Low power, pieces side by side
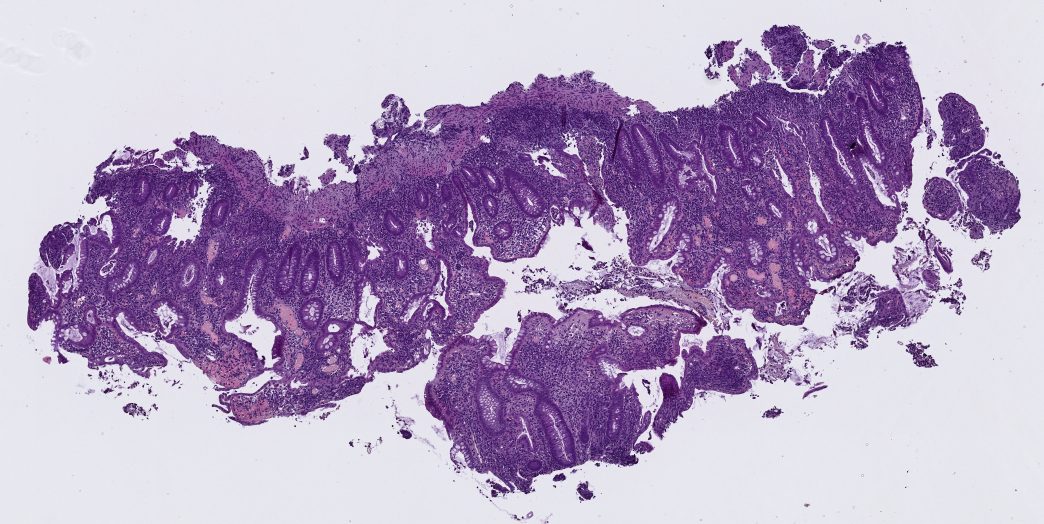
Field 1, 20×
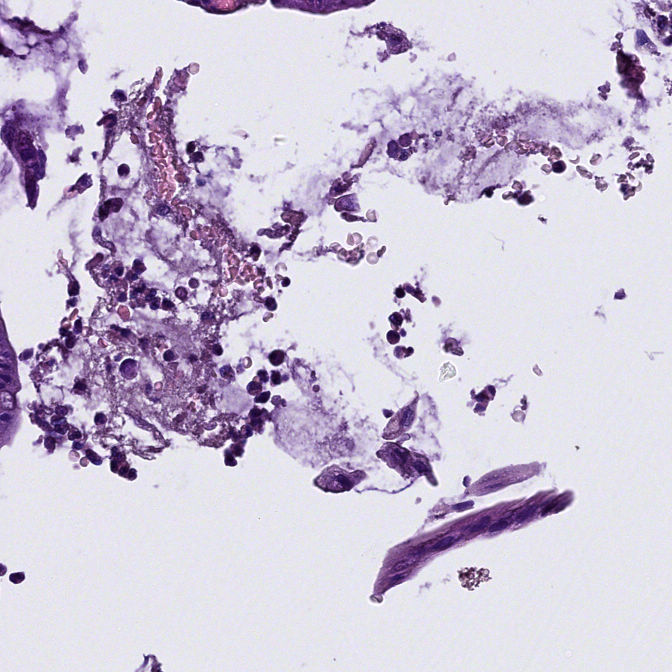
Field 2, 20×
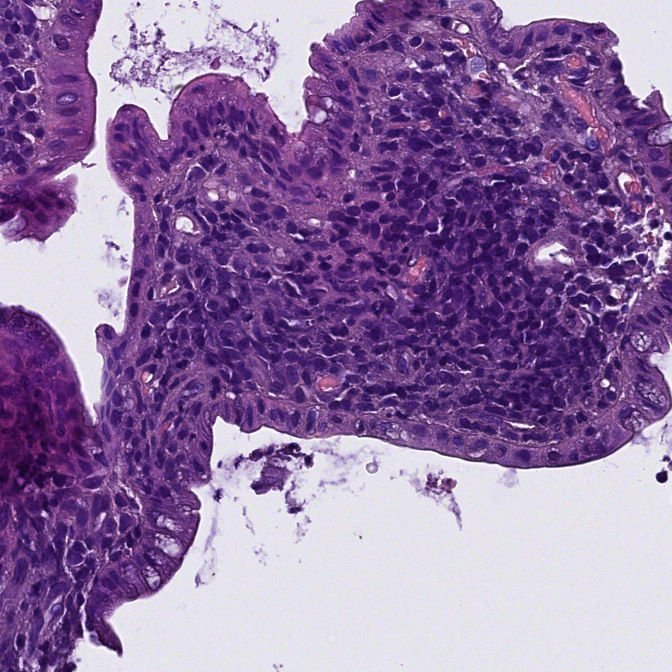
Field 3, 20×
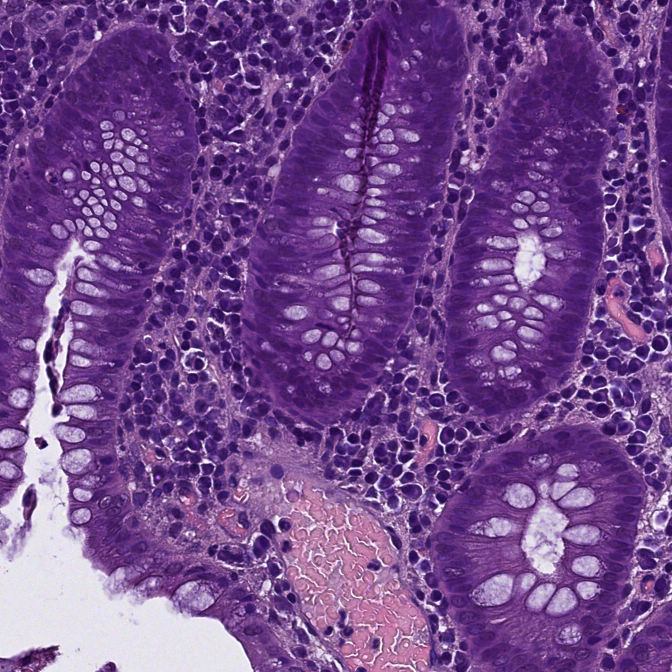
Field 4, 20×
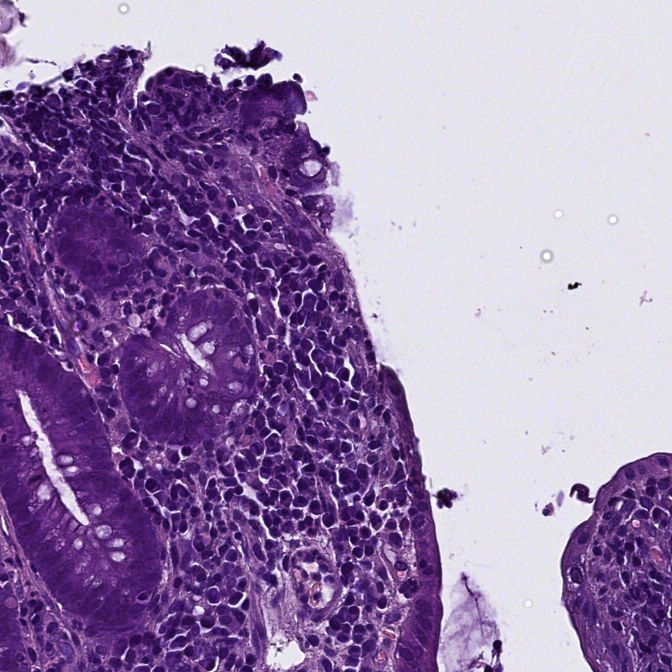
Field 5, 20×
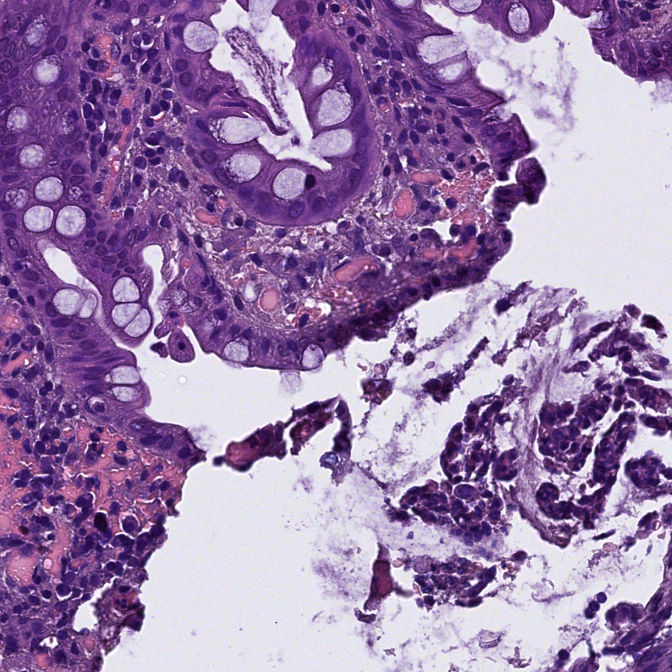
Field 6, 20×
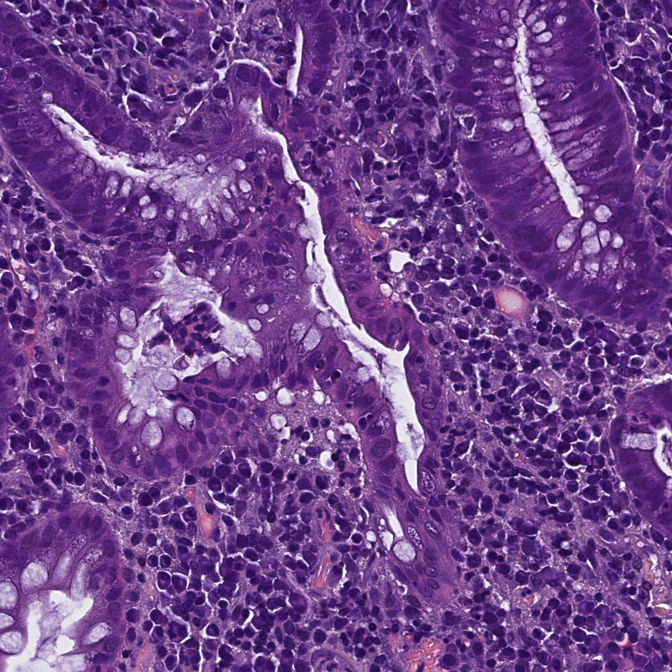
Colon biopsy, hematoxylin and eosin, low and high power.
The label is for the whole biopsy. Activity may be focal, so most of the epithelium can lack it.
Inflammatory bowel disease, active.